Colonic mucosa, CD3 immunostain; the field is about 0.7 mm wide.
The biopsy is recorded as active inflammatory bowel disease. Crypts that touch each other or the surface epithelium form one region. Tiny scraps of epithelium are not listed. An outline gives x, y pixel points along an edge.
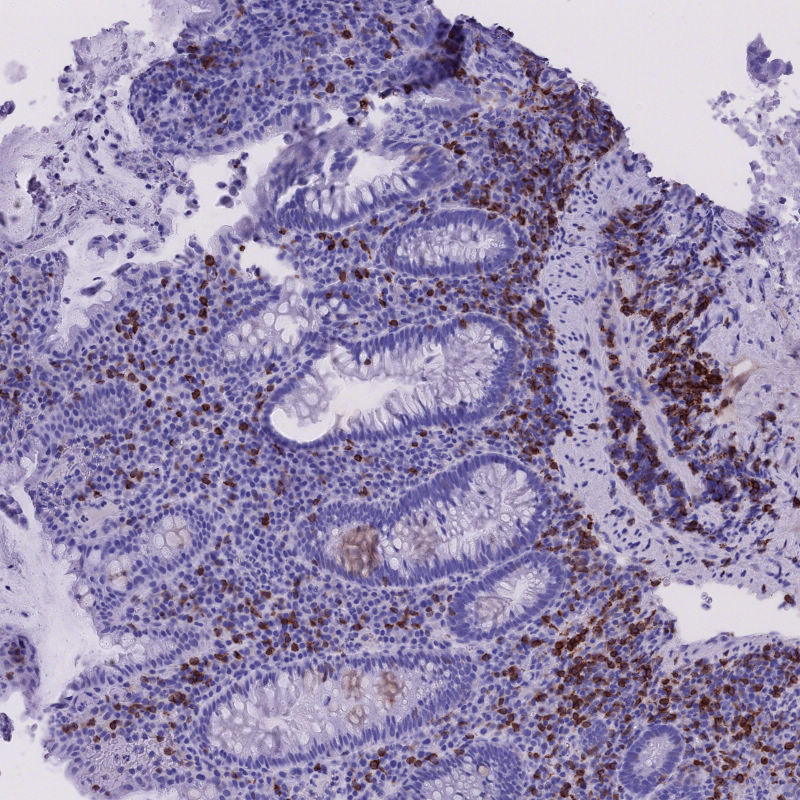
Epithelium:
450,166 431,144 381,135 370,124 331,126 333,116 316,101 289,104 240,134 179,151 204,161 242,153 227,163 235,171 229,183 216,184 229,193 216,204 231,208 246,187 243,151 279,136 284,141 253,187 247,212 212,237 213,251 224,255 250,242 272,245 298,230 334,230 446,183; excluding 384,160 383,173 370,180 362,181 353,186 349,185 348,179 356,163 356,152 362,151
180,0 200,10 197,15 182,18 180,27 189,36 209,36 229,24 235,15 233,0
388,73 383,88 395,89 404,106 426,118 458,120 478,104 465,70 443,54 411,57 402,68
447,20 437,9 431,8 417,14 397,29 395,36 413,47 422,48 444,35
58,236 55,233 45,232 38,225 34,225 23,239 15,239 0,233 0,265 6,258 46,247 55,242
202,246 198,241 191,240 177,257 164,265 159,263 125,263 110,275 107,285 90,303 76,305 72,308 66,323 62,323 55,317 46,320 39,326 32,338 32,345 36,352 57,360 76,356 84,347 107,331 121,314 127,312 128,305 141,288 158,277 170,277 196,265 202,255
517,242 511,225 492,214 445,210 397,227 382,249 384,262 401,273 464,276 510,264
96,386 67,400 59,400 49,416 12,453 0,453 0,512 23,531 29,532 34,522 41,526 40,540 53,566 63,566 64,575 69,579 67,596 89,618 98,639 110,650 99,658 84,661 58,699 47,705 48,719 41,745 46,757 65,766 66,777 88,799 126,799 138,794 164,799 231,799 230,789 222,780 191,773 123,780 107,791 86,789 79,779 94,773 95,765 88,757 84,740 66,722 52,723 49,718 56,709 71,705 82,692 117,687 144,673 182,662 201,652 210,640 205,630 191,625 142,628 124,621 121,614 134,593 176,572 208,546 217,530 218,518 214,513 191,503 170,504 125,533 84,542 41,507 30,517 10,493 13,487 27,490 36,487 46,476 50,458 70,439 127,418 137,399 135,390 125,380
199,352 215,378 309,352 261,416 265,435 293,451 478,424 511,396 520,362 511,330 484,315 353,341 340,334 362,309 348,287 285,284 226,320; excluding 396,384 394,388 384,392 384,398 378,406 368,410 360,410 347,418 337,416 332,426 315,439 299,441 283,435 272,423 271,415 277,409 280,409 286,416 295,418 301,424 315,422 319,415 327,409 333,397 329,380 334,376 361,382 378,379 391,380
565,583 556,557 522,554 545,526 548,488 535,472 499,454 465,460 389,507 331,503 295,534 306,559 366,586 416,587 502,563 469,583 448,609 448,627 464,642 488,641 523,625
0,622 0,698 20,690 26,700 24,713 31,715 38,707 36,690 41,683 37,650 10,623
477,669 466,655 421,650 284,665 213,700 196,741 248,769 328,759 431,726 470,698
522,756 501,742 463,745 416,770 383,799 520,799
625,754 620,780 632,793 650,793 650,799 705,799 692,778 665,783 683,750 682,737 672,726 649,728
Epithelium makes up about 30% of the tissue, in 14 regions, 6 cut by the border.